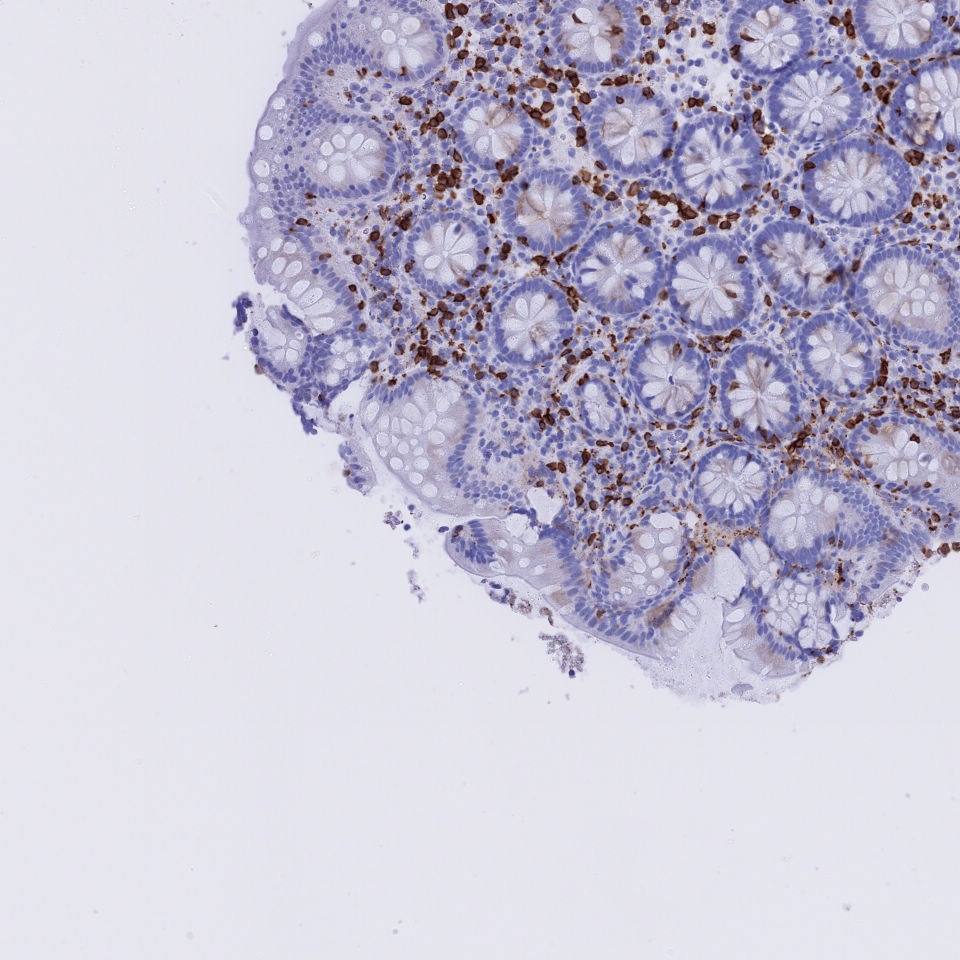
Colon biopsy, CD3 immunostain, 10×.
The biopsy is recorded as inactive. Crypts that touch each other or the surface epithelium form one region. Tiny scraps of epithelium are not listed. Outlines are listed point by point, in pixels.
Epithelium makes up about 60% of the tissue, in 17 regions, 6 cut by the border.
Epithelium:
312,12 254,130 239,217 257,284 285,300 250,317 255,301 243,292 233,329 246,333 256,370 291,390 306,436 322,429 345,439 338,455 350,489 368,496 378,485 373,453 422,505 461,521 442,548 465,573 522,581 573,629 665,664 701,620 698,600 728,552 743,583 720,598 721,635 769,681 803,680 824,666 914,563 959,540 959,436 891,413 855,428 848,456 875,488 921,504 927,518 896,521 838,468 781,477 748,449 722,443 698,460 692,499 732,541 690,563 686,518 653,505 593,582 566,506 542,520 523,479 478,458 484,417 469,384 431,366 400,381 382,377 383,345 320,225 325,210 385,192 399,168 393,136 343,105 339,84 417,85 440,69 447,38 434,0 330,0; excluding 821,555 830,552 858,554 868,559 868,565 856,587 839,586 831,583 819,570; excluding 356,383 363,394 362,399 355,407 342,403 335,411 333,409 333,403 344,391
483,93 452,118 452,139 462,157 488,173 507,173 518,168 530,152 535,127 527,108 515,98 498,91
564,0 550,26 562,61 589,75 623,67 641,34 640,8 629,0
588,114 593,152 601,165 625,177 655,174 671,158 679,189 698,207 718,212 747,204 763,187 765,150 742,115 703,117 678,137 669,102 647,86 618,84
742,2 729,19 728,45 747,72 778,77 768,96 773,121 805,145 851,131 865,110 865,87 842,65 809,58 814,21 798,0
854,4 860,39 884,59 905,62 922,57 946,33 949,0 857,0
938,56 901,84 890,102 888,125 922,151 959,152 959,57
440,210 422,217 410,230 403,269 422,291 448,299 472,288 486,274 491,238 473,216
539,167 508,187 500,208 503,224 519,246 552,256 579,240 590,221 591,203 576,177 558,167
575,259 577,285 585,300 602,313 638,314 666,292 682,322 704,334 715,334 743,323 756,302 756,281 746,258 734,243 719,236 691,241 666,266 650,233 626,221 614,221 597,230
755,238 754,259 781,297 816,308 835,304 846,292 892,338 959,368 959,282 939,259 896,245 874,252 850,280 840,253 804,223 777,221
871,138 840,141 805,162 803,194 825,218 861,228 901,213 909,202 913,176 904,157
541,278 522,281 506,294 495,312 493,340 511,365 536,367 550,363 571,339 570,304
585,375 573,388 579,417 594,434 612,437 623,424 617,395 600,376
651,335 628,362 631,383 648,411 663,419 679,419 695,410 707,395 708,365 690,340 672,334
746,344 729,357 719,376 723,416 738,435 778,444 801,420 798,386 780,356 761,345
817,315 798,337 804,372 830,397 862,399 875,382 875,348 869,334 839,313